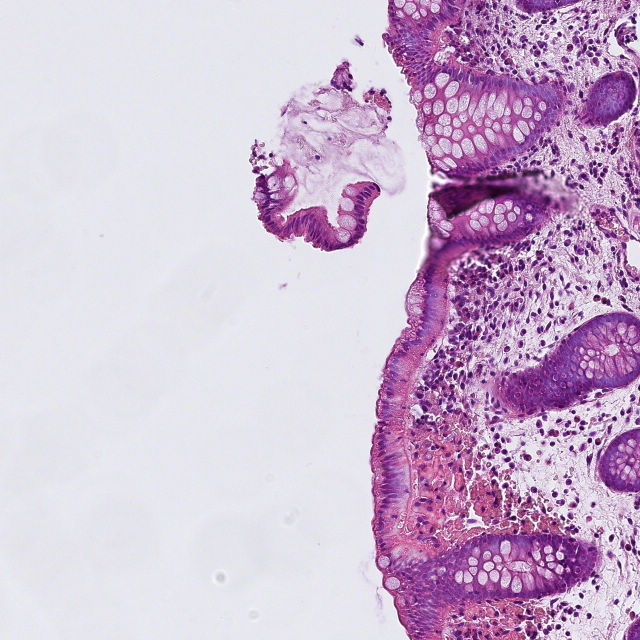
Colonic mucosa, H&E; the field is about 0.6 mm wide.
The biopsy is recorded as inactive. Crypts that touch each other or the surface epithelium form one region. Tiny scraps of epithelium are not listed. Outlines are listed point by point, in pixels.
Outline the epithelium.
(345, 61) (336, 69) (330, 83) (337, 90) (350, 92) (353, 90) (353, 76) (350, 71) (350, 64)
(388, 0) (384, 39) (416, 102) (421, 138) (433, 141) (428, 157) (437, 173) (475, 178) (522, 155) (556, 124) (566, 101) (560, 82) (481, 72) (443, 56) (442, 36) (465, 0)
(515, 3) (520, 10) (533, 15) (564, 8) (585, 0) (515, 0)
(627, 73) (609, 73) (592, 87) (582, 109) (582, 119) (586, 124) (606, 126) (632, 108) (637, 86)
(257, 177) (252, 199) (266, 230) (283, 241) (302, 237) (313, 247) (326, 252) (347, 249) (359, 242) (366, 231) (371, 206) (381, 192) (380, 186) (372, 181) (349, 184) (341, 194) (347, 204) (338, 207) (333, 224) (322, 206) (291, 210) (300, 184) (289, 166) (283, 164)
(526, 185) (443, 184) (431, 195) (426, 260) (406, 297) (407, 326) (382, 371) (371, 448) (375, 559) (410, 639) (445, 639) (447, 615) (456, 607) (565, 593) (601, 562) (594, 544) (555, 531) (494, 530) (429, 546) (396, 530) (408, 516) (412, 494) (405, 432) (410, 393) (446, 325) (456, 263) (471, 250) (500, 248) (540, 232) (568, 209) (565, 200)
(639, 319) (620, 311) (594, 317) (538, 366) (498, 381) (493, 393) (530, 416) (566, 409) (594, 391) (626, 388) (639, 377)
(639, 427) (619, 435) (599, 461) (600, 477) (613, 491) (639, 493)
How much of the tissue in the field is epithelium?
About 40%.